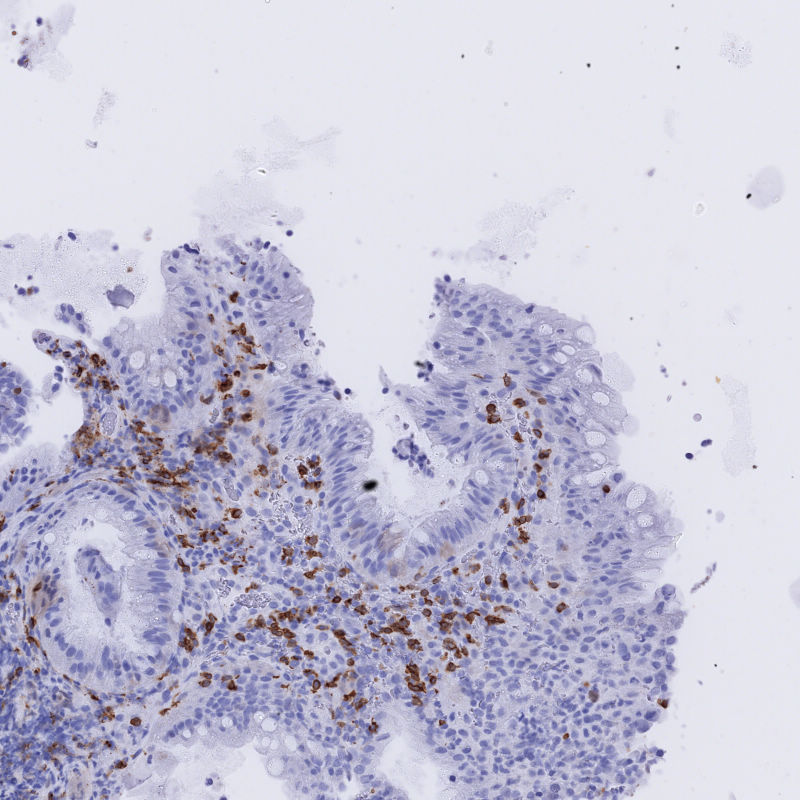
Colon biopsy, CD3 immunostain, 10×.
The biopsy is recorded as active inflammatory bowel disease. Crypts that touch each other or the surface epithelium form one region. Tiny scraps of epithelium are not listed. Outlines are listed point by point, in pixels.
Epithelium:
(189, 243) (160, 259) (160, 316) (143, 321) (124, 316) (93, 342) (114, 367) (132, 414) (163, 427) (188, 417) (204, 400) (214, 362) (208, 302)
(222, 241) (247, 284) (247, 315) (273, 379) (263, 404) (270, 433) (285, 453) (323, 462) (330, 525) (365, 575) (394, 582) (462, 552) (497, 520) (519, 460) (506, 433) (474, 409) (478, 390) (492, 387) (502, 365) (556, 438) (561, 521) (580, 560) (584, 597) (625, 628) (681, 626) (675, 586) (651, 593) (646, 576) (661, 569) (677, 530) (655, 493) (618, 467) (616, 440) (629, 414) (605, 379) (602, 357) (581, 335) (586, 323) (488, 284) (434, 281) (431, 305) (440, 320) (429, 344) (431, 375) (402, 403) (442, 466) (459, 475) (460, 489) (445, 510) (416, 524) (383, 504) (367, 476) (374, 429) (362, 413) (330, 398) (335, 381) (315, 368) (315, 300) (297, 267) (278, 249) (265, 251) (258, 238) (244, 247)
(62, 367) (56, 365) (43, 379) (41, 391) (35, 392) (33, 383) (22, 371) (7, 361) (0, 361) (0, 456) (11, 448) (20, 447) (32, 432) (27, 416) (34, 397) (40, 395) (50, 404) (50, 400) (60, 392)
(54, 307) (53, 317) (57, 322) (70, 326) (81, 336) (89, 339) (93, 338) (93, 328) (86, 312) (80, 309) (79, 304) (74, 305) (63, 301)
(55, 445) (42, 442) (24, 447) (0, 465) (0, 523) (19, 495) (28, 492) (61, 464)
(88, 482) (34, 530) (29, 611) (65, 673) (113, 693) (131, 692) (157, 679) (177, 654) (173, 553) (137, 498); excluding (118, 531) (118, 540) (122, 544) (119, 551) (112, 548) (105, 552) (89, 543) (79, 548) (72, 558) (68, 557) (66, 548) (72, 533) (81, 527) (90, 525) (94, 519) (109, 524)
(151, 734) (151, 740) (163, 747) (200, 743) (209, 749) (236, 749) (255, 739) (268, 774) (282, 780) (297, 799) (339, 799) (335, 793) (352, 780) (359, 792) (350, 799) (410, 799) (378, 768) (393, 736) (406, 732) (415, 748) (445, 772) (451, 799) (492, 799) (473, 769) (441, 743) (426, 704) (408, 694) (375, 710) (358, 747) (334, 752) (311, 745) (309, 720) (300, 700) (266, 684) (240, 682) (225, 675) (164, 714)
Epithelium makes up about 40% of the tissue, in 7 regions, 3 cut by the border.